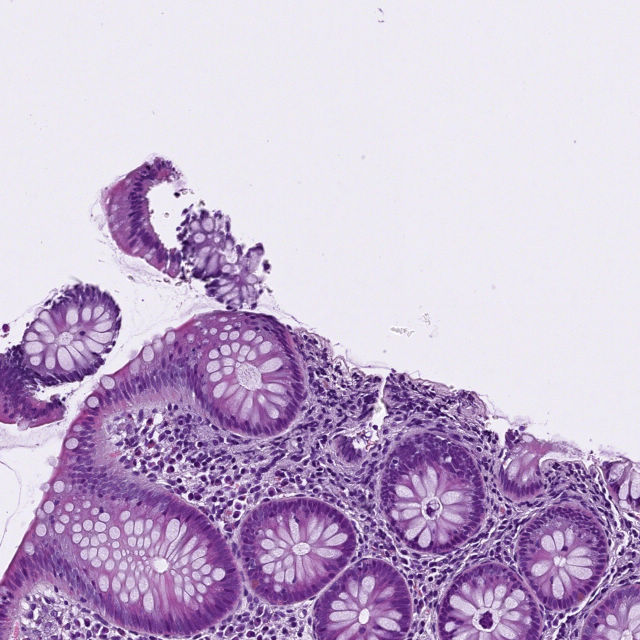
Colonic mucosa, H&E; the field is about 0.6 mm wide.
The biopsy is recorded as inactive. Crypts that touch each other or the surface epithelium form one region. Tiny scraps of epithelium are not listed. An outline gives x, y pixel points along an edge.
Epithelium:
166,159 144,163 107,193 109,231 129,256 169,277 203,282 224,308 156,335 79,405 0,582 0,639 10,639 38,588 62,592 122,627 174,638 215,624 239,599 239,572 217,527 127,472 106,432 116,413 181,401 227,430 263,439 287,429 307,398 287,330 254,311 263,245 245,250 219,209 188,214 179,249 167,248 155,231 147,194 175,173
112,296 88,284 69,288 38,314 16,345 0,353 1,423 32,429 64,419 65,399 40,399 37,393 81,381 105,363 122,326
248,515 239,540 242,563 256,593 275,605 298,603 341,573 315,605 317,638 405,638 413,617 412,602 396,569 382,560 369,559 343,571 357,545 353,525 343,513 311,498 286,498 263,504
338,434 332,442 333,452 343,463 352,466 358,464 363,456 361,451 354,446 353,438 344,434
420,432 408,436 388,457 380,506 406,546 437,556 477,533 488,500 468,450 453,440
594,515 566,504 530,521 516,548 525,582 490,562 461,573 440,604 440,639 541,639 536,600 556,611 568,610 597,587 607,570 608,541
510,431 505,437 497,478 504,493 521,500 531,498 543,489 540,459 550,452 550,447 528,432
617,455 603,465 607,487 617,503 639,513 639,466
639,583 628,583 613,592 591,614 581,639 639,639
Epithelium makes up about 60% of the tissue, in 9 regions, 6 cut by the border.